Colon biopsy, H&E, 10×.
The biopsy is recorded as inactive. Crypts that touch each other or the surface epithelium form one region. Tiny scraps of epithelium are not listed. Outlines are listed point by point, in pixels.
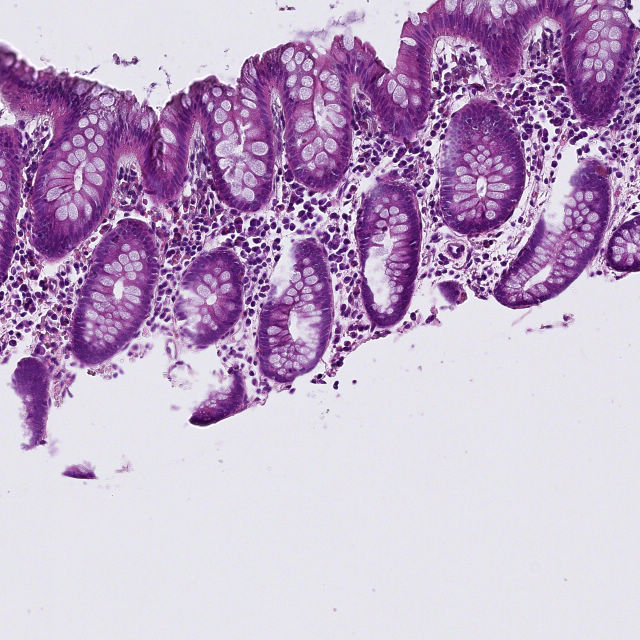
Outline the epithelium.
10,126 0,127 0,289 12,261 22,201 23,139 20,132
632,2 505,0 494,9 490,0 439,0 404,24 392,69 357,37 338,35 322,52 310,41 289,42 248,60 234,85 198,81 158,113 100,83 37,70 0,44 0,91 10,109 53,123 31,191 31,243 56,261 86,239 110,205 122,157 136,159 154,201 177,197 188,177 196,125 220,199 245,213 262,209 273,194 274,92 284,110 290,170 309,188 334,189 353,150 353,88 369,97 386,133 411,138 432,108 432,61 442,39 474,44 493,73 508,79 531,32 553,23 573,107 591,126 601,125 620,107 638,31 629,15
485,100 469,103 453,117 439,169 439,206 444,220 453,230 471,237 494,230 511,217 527,179 525,155 512,120
139,220 123,220 94,251 70,334 74,355 86,365 117,354 151,311 162,264 150,229
229,250 212,250 191,265 174,306 182,333 202,348 224,337 244,308 245,270
310,240 293,247 289,284 263,307 259,319 259,367 263,375 283,385 321,362 332,335 333,284 322,248
397,181 379,183 366,194 357,214 355,229 359,258 364,266 372,251 383,247 386,236 392,240 385,261 389,287 387,303 377,303 367,277 361,279 366,313 371,322 380,328 395,325 408,311 422,249 423,228 413,193 408,186
600,162 586,161 571,178 558,229 539,220 496,284 499,303 513,310 538,306 564,292 591,264 612,208 610,175
639,215 621,224 607,244 607,264 624,274 639,271
26,358 18,364 13,384 24,406 31,443 37,445 43,441 47,432 51,376 42,362
239,372 231,370 228,374 228,385 213,391 202,402 191,418 194,424 202,427 215,424 235,414 241,408 246,386
440,283 439,287 443,296 451,305 456,306 462,304 467,299 467,293 461,283 456,281 444,281
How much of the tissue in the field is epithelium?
About 55%.